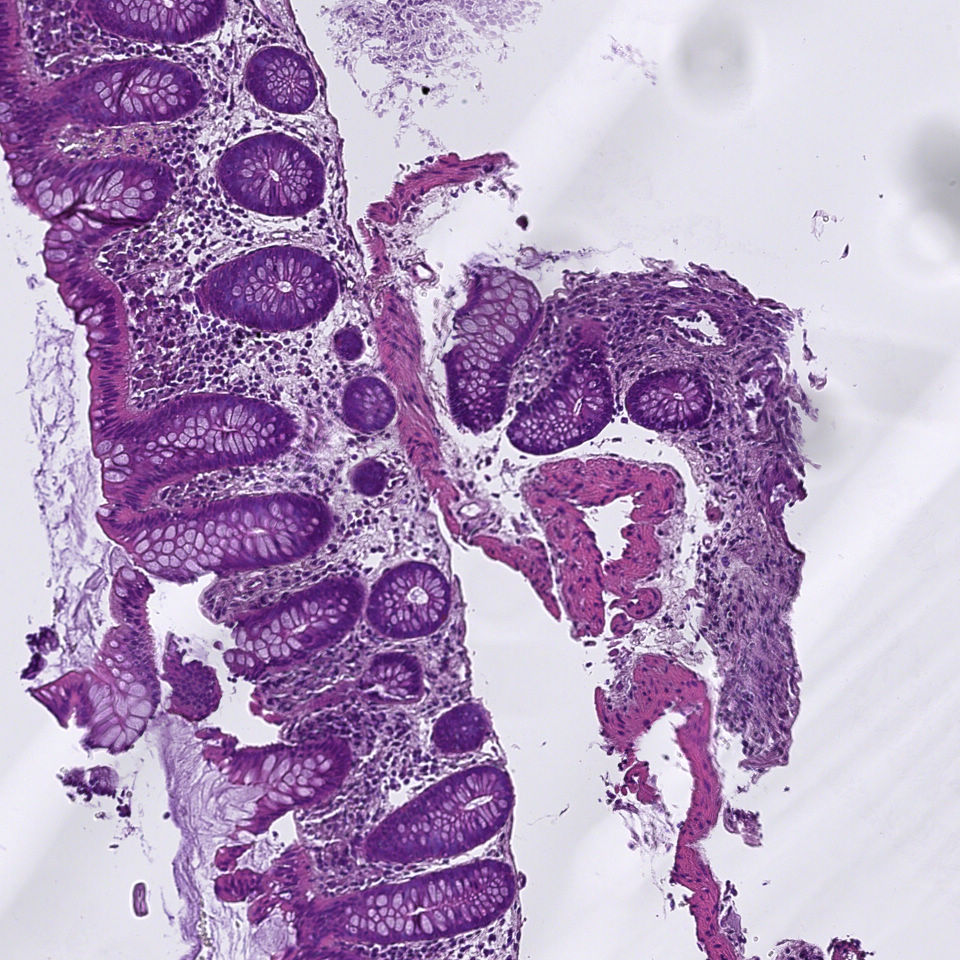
Colon biopsy, H&E, 10×.
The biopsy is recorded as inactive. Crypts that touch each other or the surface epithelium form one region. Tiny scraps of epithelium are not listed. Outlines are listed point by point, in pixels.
Epithelium:
0,0 0,143 20,201 49,224 42,254 47,275 75,323 85,328 90,440 105,500 96,519 125,552 109,571 115,624 92,666 40,686 35,695 59,721 75,717 86,730 87,746 114,755 131,749 159,715 150,579 183,585 209,573 222,577 295,563 324,545 334,518 319,499 291,492 149,508 177,480 280,457 298,432 284,409 238,394 188,394 145,411 129,404 136,352 122,296 98,268 99,252 114,234 156,217 172,194 173,175 149,158 73,157 60,146 66,126 171,122 196,108 203,89 186,68 152,57 105,62 60,84 38,83 17,2
85,0 100,26 147,43 195,41 216,30 227,0
260,50 247,63 244,72 250,93 260,104 277,113 297,115 305,111 318,92 316,76 308,60 282,46
452,0 456,13 479,31 493,26 503,28 532,3 530,0
339,281 317,253 275,245 216,269 197,291 197,303 254,329 291,332 329,314 339,296
219,161 216,175 221,186 253,212 295,217 323,200 327,182 322,163 305,144 286,134 269,132 245,139
349,325 335,335 332,348 337,356 350,362 361,356 365,350 365,345 359,330
374,376 353,380 342,397 344,422 366,434 383,430 393,420 398,407 389,386
507,267 487,267 473,278 444,358 451,415 477,434 501,420 514,365 544,313 533,282
599,326 578,325 573,330 575,345 566,366 517,411 507,436 520,451 551,456 595,438 608,424 615,409 614,391 607,369 607,344
628,391 625,404 632,420 659,433 698,428 713,404 707,380 692,367 669,367 652,372
374,459 361,463 350,476 350,481 355,490 369,497 378,495 389,479 388,470 381,462
363,587 350,577 328,577 254,613 236,615 227,624 234,646 224,654 224,663 249,680 303,665 353,628 363,608
424,561 408,561 387,570 373,587 366,617 388,638 401,641 429,635 449,616 455,597 452,584 436,566
167,653 163,657 163,670 171,689 171,710 192,724 206,720 218,709 223,695 216,674 198,660 186,661 179,654
190,745 204,762 198,778 203,809 223,828 216,836 215,899 244,902 247,919 255,926 279,908 296,937 294,945 283,948 281,959 363,959 328,946 332,940 386,946 445,939 492,924 516,896 512,869 493,859 334,900 311,895 313,868 299,845 288,847 264,871 238,868 239,859 276,820 324,801 341,787 352,766 351,750 335,738 238,747 217,727 201,729
374,656 360,681 366,689 366,697 387,706 406,707 417,703 424,692 424,672 418,659 404,652
509,776 493,765 480,765 441,780 391,813 367,838 365,856 412,863 460,855 485,843 513,811 516,798
481,707 463,704 442,716 432,734 438,750 446,754 459,754 480,747 490,731 489,720
Epithelium makes up about 35% of the tissue, in 19 regions, 4 cut by the border.